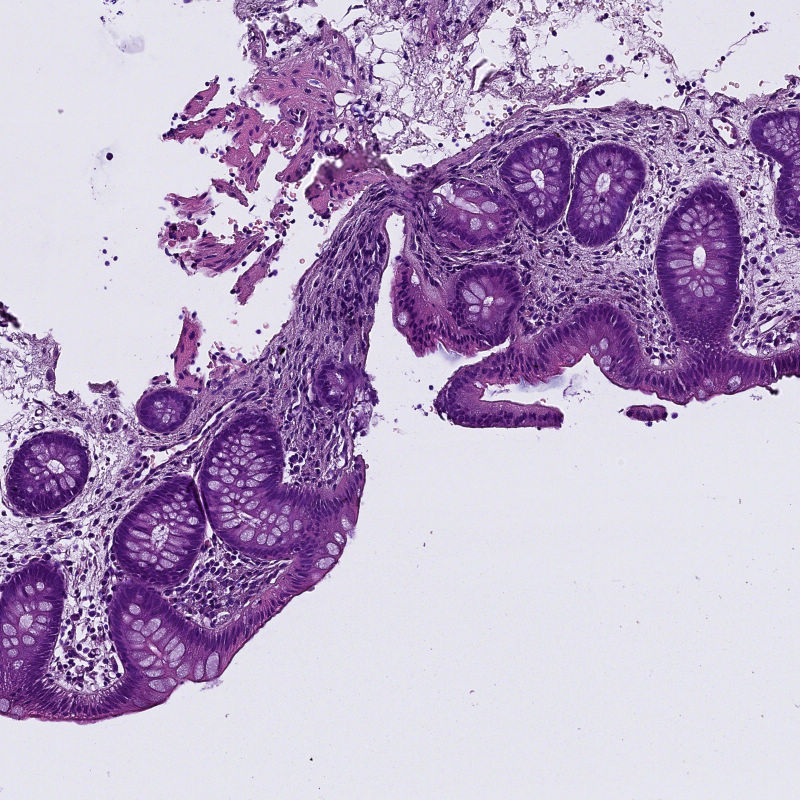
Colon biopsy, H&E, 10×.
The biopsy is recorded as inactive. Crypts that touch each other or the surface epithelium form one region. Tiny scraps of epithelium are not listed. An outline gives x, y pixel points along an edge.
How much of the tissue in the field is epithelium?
About 35%.
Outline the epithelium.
788,109 756,119 749,135 761,152 779,164 775,213 784,227 799,232 799,110
799,345 759,356 740,352 731,343 744,248 738,207 717,177 704,180 678,203 658,237 660,292 680,339 679,356 667,366 655,365 643,353 628,316 606,302 584,307 523,341 517,314 525,293 506,266 467,270 436,299 402,254 391,282 392,322 417,355 434,354 443,346 471,356 509,341 502,351 461,368 435,401 438,412 471,429 560,427 564,417 555,407 489,400 485,393 494,386 536,387 587,355 613,384 683,406 764,388 784,377 799,378
425,192 423,207 433,226 464,242 496,245 513,228 515,215 505,197 475,181 449,177
519,145 501,167 500,179 532,226 544,229 566,213 571,234 594,249 618,234 646,181 644,162 634,150 599,144 574,167 570,148 556,134
322,363 314,379 314,388 325,405 346,413 361,403 374,406 379,403 378,393 363,362 333,355
364,460 331,487 285,481 274,419 256,409 237,416 214,439 197,482 167,479 116,529 112,550 133,579 110,607 124,669 112,686 80,692 52,677 67,595 61,572 32,563 11,577 0,601 0,715 91,725 159,706 187,682 215,682 272,607 286,607 337,565 358,522; excluding 208,524 227,545 250,557 288,562 274,581 263,579 247,592 248,604 236,618 212,628 182,616 152,588 175,585 190,573
75,436 49,431 21,446 6,480 6,496 17,510 31,518 45,516 83,491 92,463
177,388 156,390 141,401 137,408 137,415 147,429 167,435 178,430 187,421 193,408 193,402 186,393
627,411 629,418 647,424 660,421 667,417 666,411 659,406 640,405 631,407